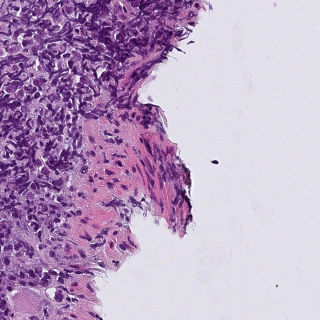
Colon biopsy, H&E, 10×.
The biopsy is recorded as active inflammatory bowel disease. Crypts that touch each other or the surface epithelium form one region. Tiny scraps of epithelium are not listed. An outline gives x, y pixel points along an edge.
There is no epithelium in this field.